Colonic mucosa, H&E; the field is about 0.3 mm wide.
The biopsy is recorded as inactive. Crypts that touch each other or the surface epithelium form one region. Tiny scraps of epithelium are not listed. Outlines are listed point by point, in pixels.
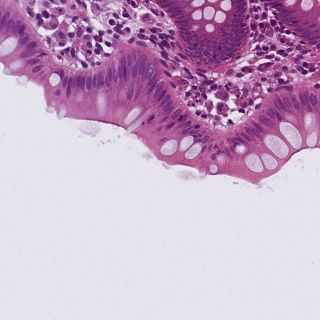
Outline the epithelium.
(0, 0) (3, 71) (41, 87) (47, 104) (68, 118) (121, 127) (169, 164) (252, 183) (296, 153) (319, 149) (317, 87) (286, 86) (243, 123) (214, 130) (182, 102) (151, 51) (122, 43) (101, 65) (62, 65) (21, 10)
(153, 0) (173, 22) (182, 55) (196, 67) (220, 69) (245, 51) (250, 33) (246, 0)
(261, 0) (282, 23) (319, 53) (319, 0)
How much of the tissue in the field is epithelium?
About 60%.